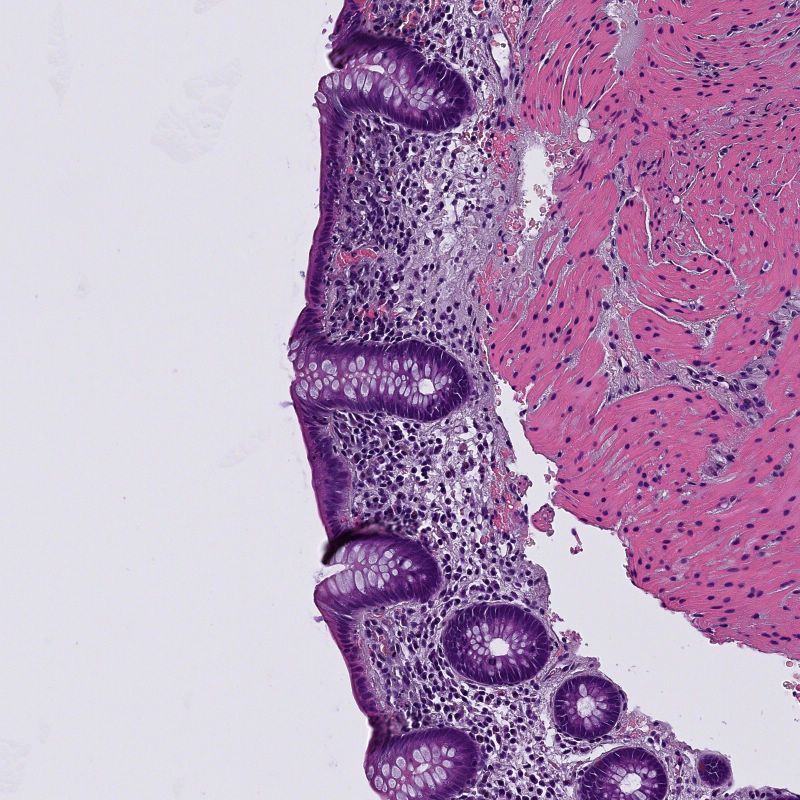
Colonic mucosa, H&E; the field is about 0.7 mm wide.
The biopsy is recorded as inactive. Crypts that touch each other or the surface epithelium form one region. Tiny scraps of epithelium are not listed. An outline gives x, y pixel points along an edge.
Epithelium:
(343, 0) (331, 37) (332, 71) (321, 79) (315, 95) (320, 113) (319, 217) (309, 252) (304, 319) (296, 321) (288, 343) (294, 371) (290, 395) (327, 537) (323, 560) (343, 567) (316, 587) (314, 601) (371, 729) (364, 770) (382, 799) (450, 799) (473, 785) (481, 766) (478, 747) (451, 727) (397, 730) (377, 693) (360, 639) (365, 612) (424, 603) (438, 592) (443, 578) (436, 559) (417, 541) (390, 531) (363, 530) (351, 520) (352, 476) (336, 452) (329, 423) (335, 410) (429, 424) (460, 410) (470, 399) (473, 381) (465, 367) (436, 346) (415, 339) (389, 345) (341, 343) (326, 332) (344, 195) (345, 137) (354, 116) (378, 113) (435, 134) (457, 127) (473, 114) (475, 103) (464, 77) (452, 67) (427, 60) (404, 40) (375, 34) (369, 28) (368, 0)
(448, 621) (442, 636) (447, 659) (477, 683) (502, 687) (524, 682) (550, 658) (553, 643) (544, 624) (517, 605) (476, 604)
(581, 674) (559, 688) (554, 697) (552, 716) (563, 732) (581, 740) (591, 740) (608, 733) (621, 713) (621, 694) (606, 678)
(578, 790) (578, 799) (663, 799) (669, 781) (655, 755) (639, 747) (620, 747) (589, 767)
(709, 751) (701, 756) (698, 762) (698, 772) (704, 783) (716, 788) (725, 785) (729, 781) (731, 769) (729, 761) (724, 755) (717, 751)
Epithelium makes up about 20% of the tissue, in 5 regions, 2 cut by the border.